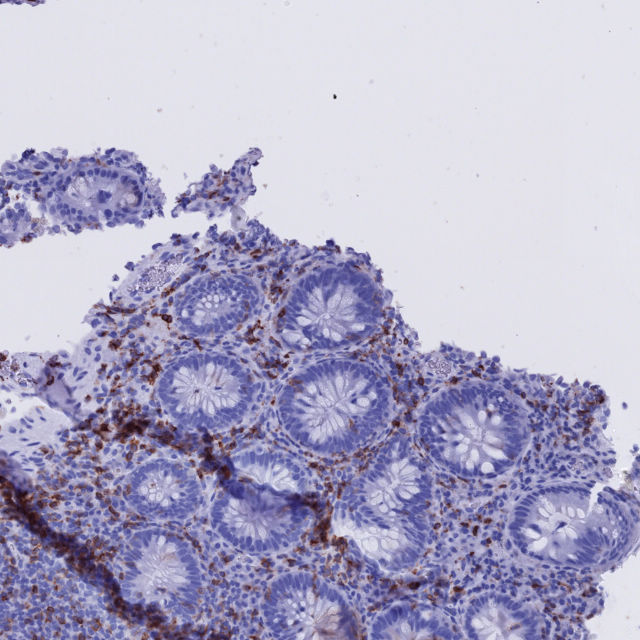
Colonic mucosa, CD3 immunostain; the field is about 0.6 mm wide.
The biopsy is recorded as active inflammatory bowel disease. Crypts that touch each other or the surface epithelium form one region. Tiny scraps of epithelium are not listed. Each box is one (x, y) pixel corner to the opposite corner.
Epithelium:
(0, 208) to (47, 248)
(43, 165) to (144, 228)
(157, 354) to (257, 434)
(175, 273) to (259, 336)
(274, 265) to (384, 352)
(278, 360) to (390, 455)
(418, 383) to (526, 480)
(126, 460) to (204, 519)
(211, 450) to (313, 554)
(333, 434) to (433, 572)
(509, 484) to (638, 568)
(118, 527) to (205, 623)
(262, 572) to (361, 639)
(371, 604) to (463, 639)
(464, 592) to (548, 639)
Epithelium makes up about 40% of the tissue, in 15 regions, 5 cut by the border.